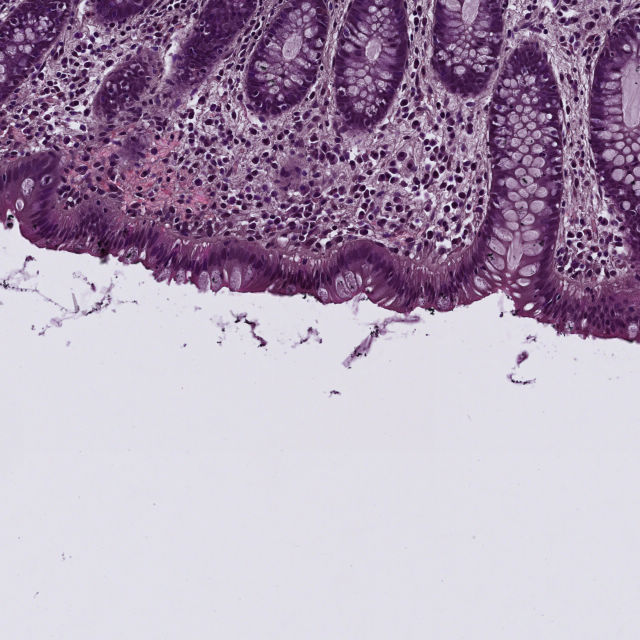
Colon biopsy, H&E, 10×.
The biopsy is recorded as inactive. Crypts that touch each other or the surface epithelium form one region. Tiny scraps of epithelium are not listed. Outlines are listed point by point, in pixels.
Epithelium:
639,17 614,28 588,102 596,172 622,217 629,269 612,282 566,282 555,269 566,187 564,106 551,62 533,36 504,63 494,85 487,214 474,242 453,258 416,262 371,240 305,257 236,238 186,241 100,199 65,210 59,204 61,161 47,151 0,168 0,223 17,221 24,237 42,249 129,260 161,280 216,293 307,295 326,305 366,296 405,315 417,308 447,312 503,292 521,317 561,333 639,343
73,0 27,0 0,26 0,108 74,17
91,18 101,26 123,23 142,13 156,0 90,0
156,53 142,50 115,69 105,79 94,100 94,113 112,121 132,105 162,69
258,0 210,0 173,57 166,83 176,99 195,91 213,73 253,16
324,0 289,0 265,29 244,81 259,118 273,120 291,111 315,83 331,21
403,0 354,0 338,33 335,123 345,135 373,130 397,97 411,46
435,0 433,71 451,93 476,97 487,89 497,67 508,0
Epithelium makes up about 50% of the tissue, in 8 regions, 7 cut by the border.